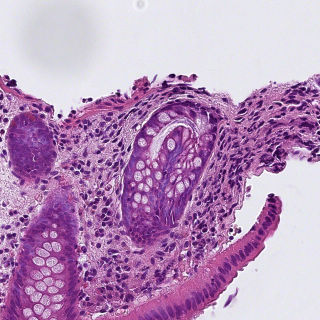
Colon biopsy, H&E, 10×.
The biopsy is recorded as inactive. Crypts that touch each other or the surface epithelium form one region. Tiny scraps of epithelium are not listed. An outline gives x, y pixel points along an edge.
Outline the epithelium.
24,113 10,125 7,143 15,175 25,181 35,181 52,168 56,148 46,123 32,113
197,100 161,107 135,138 120,205 121,224 139,247 157,244 177,224 214,151 221,120
0,319 195,319 263,251 280,223 282,202 270,194 250,230 188,281 129,313 90,319 80,308 77,203 72,193 58,188 22,240
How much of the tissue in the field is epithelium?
About 40%.